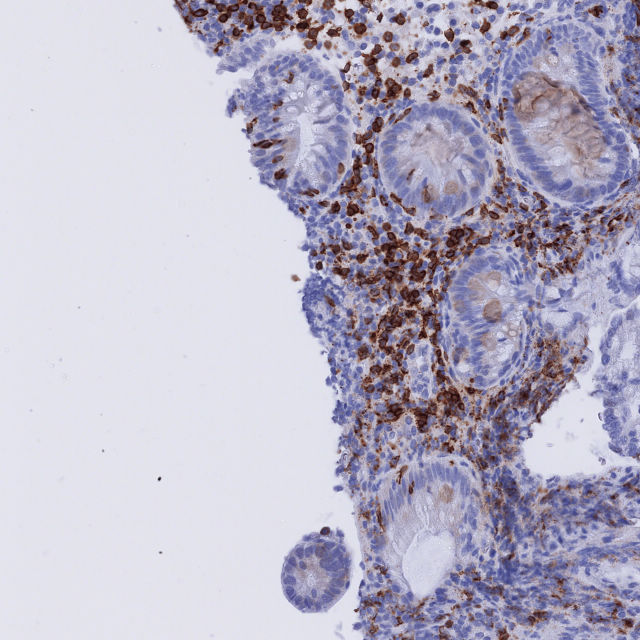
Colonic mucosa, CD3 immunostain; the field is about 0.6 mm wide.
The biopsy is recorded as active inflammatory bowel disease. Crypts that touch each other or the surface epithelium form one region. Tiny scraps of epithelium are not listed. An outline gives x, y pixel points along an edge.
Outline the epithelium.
240,47 225,67 253,72 241,96 261,181 286,199 326,193 345,171 350,150 339,81 314,57 276,52 270,37
422,103 404,112 385,134 381,166 405,208 453,216 475,203 487,185 488,144 456,109
551,24 527,31 506,62 502,103 520,163 549,194 588,204 616,189 631,148 607,106 594,35
472,258 450,288 450,361 459,378 476,391 504,379 522,356 528,319 554,335 609,322 589,394 601,402 611,451 639,464 639,207 612,263 585,275 535,283 501,254
454,463 434,460 400,472 373,505 366,557 396,601 414,595 405,573 405,556 414,544 447,535 457,561 478,547 482,496
339,539 305,539 288,550 281,575 283,592 299,610 321,612 332,606 347,588 352,557
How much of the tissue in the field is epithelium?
About 35%.